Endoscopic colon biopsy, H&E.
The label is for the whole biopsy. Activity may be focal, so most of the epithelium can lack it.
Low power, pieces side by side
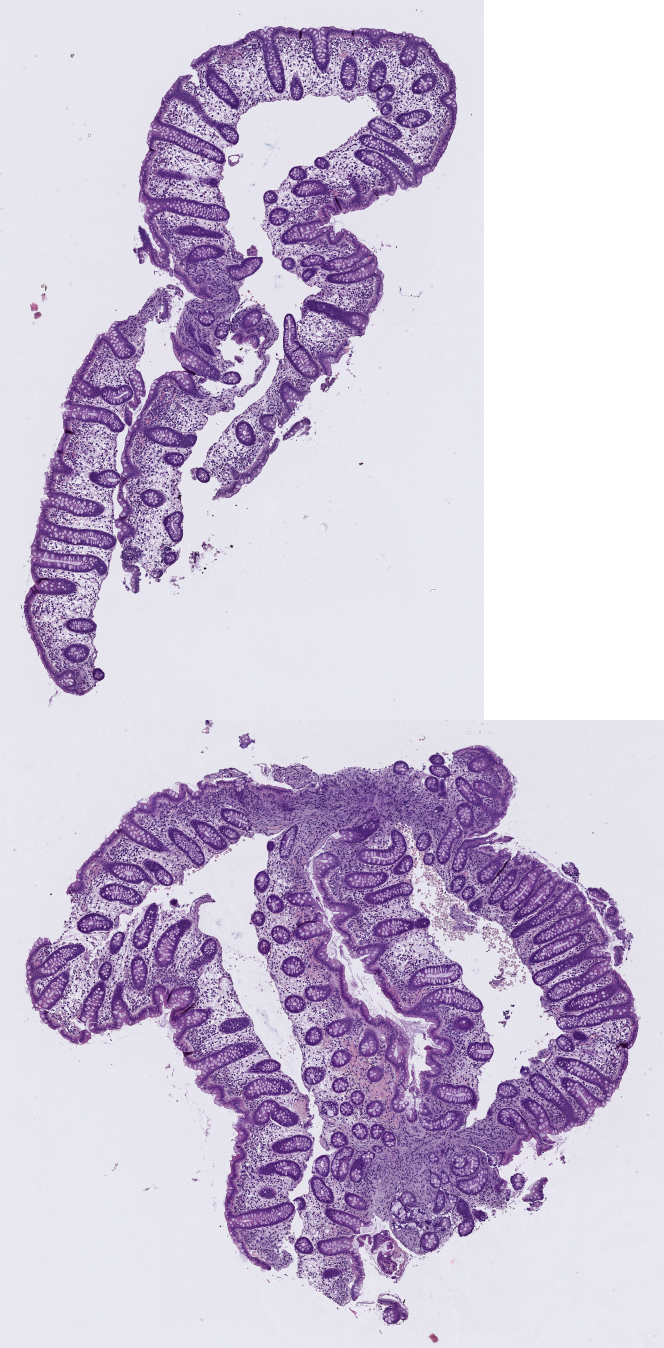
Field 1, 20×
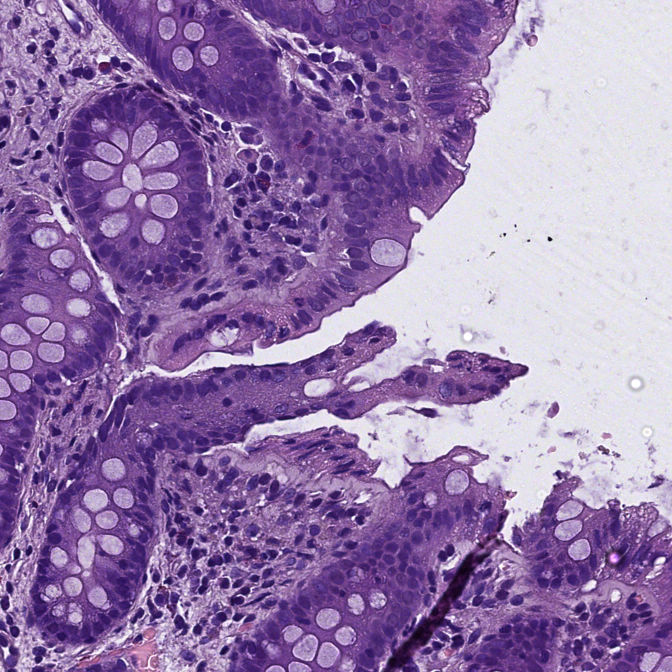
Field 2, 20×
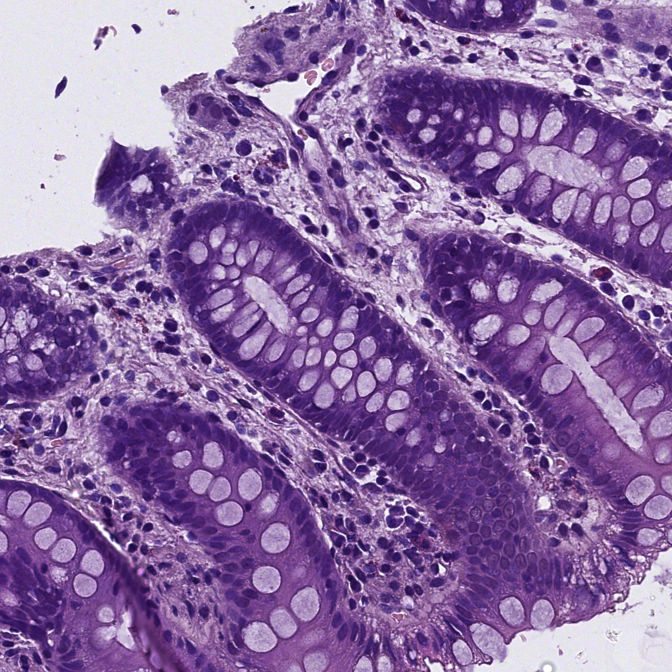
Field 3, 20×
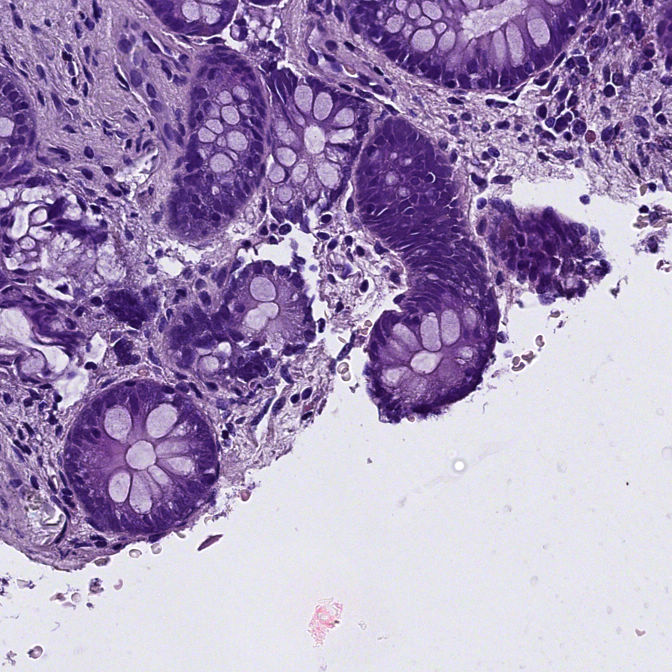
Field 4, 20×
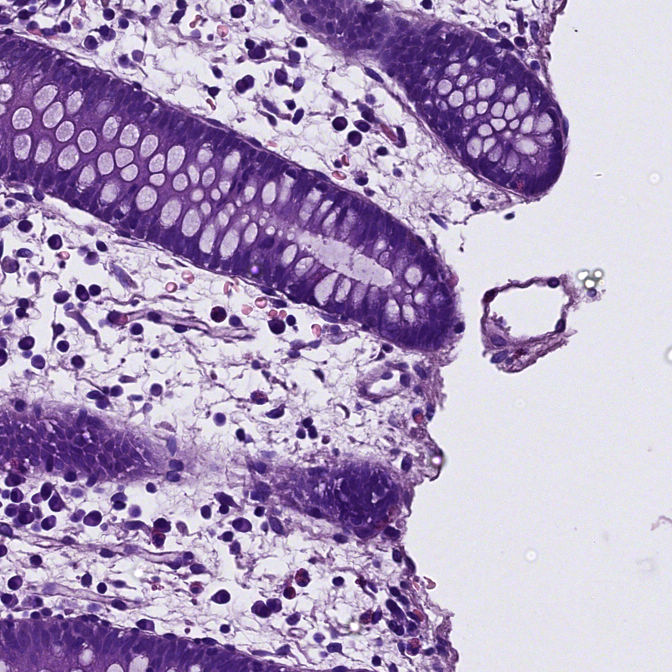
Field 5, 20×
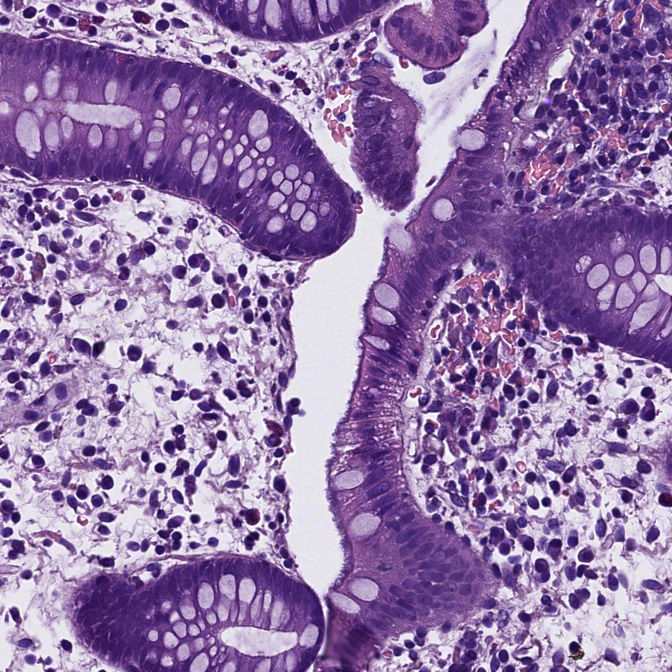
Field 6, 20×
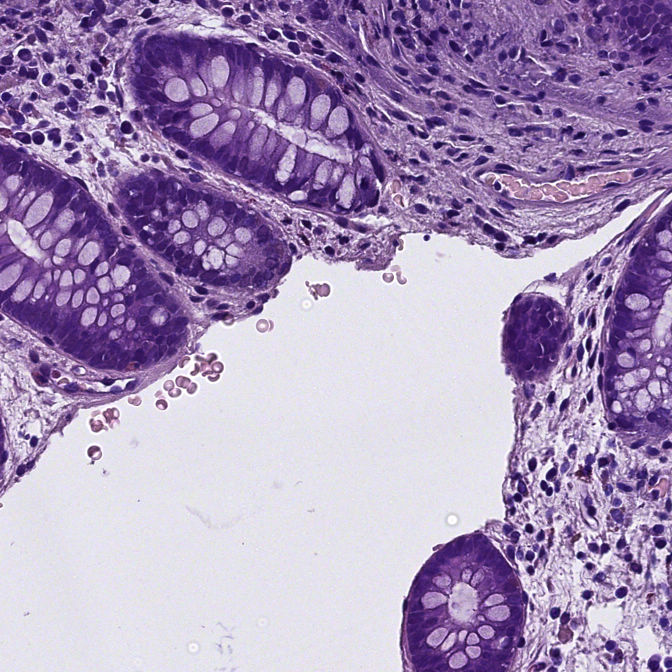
Inactive: the epithelium is free of neutrophils.